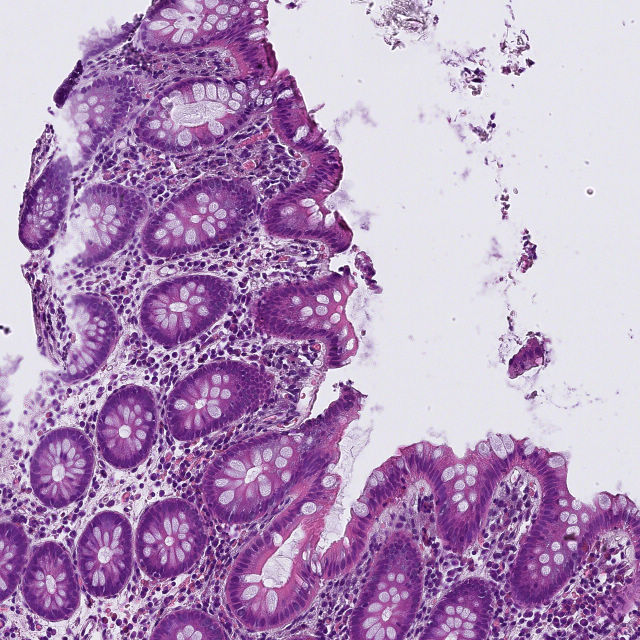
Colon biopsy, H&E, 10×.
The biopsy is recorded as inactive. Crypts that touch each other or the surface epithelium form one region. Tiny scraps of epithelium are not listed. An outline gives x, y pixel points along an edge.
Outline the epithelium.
(127, 75) (108, 73) (70, 91) (64, 106) (67, 119) (76, 129) (76, 158) (65, 154) (52, 162) (27, 191) (18, 238) (29, 251) (38, 252) (50, 244) (66, 217) (72, 176) (124, 124) (140, 92) (137, 83)
(92, 33) (84, 44) (85, 60) (135, 36) (161, 55) (226, 50) (235, 61) (235, 74) (191, 77) (167, 87) (138, 120) (138, 135) (155, 149) (187, 156) (222, 144) (253, 118) (268, 115) (279, 137) (308, 166) (298, 182) (268, 205) (267, 231) (281, 239) (320, 241) (337, 254) (350, 249) (352, 229) (328, 206) (343, 175) (342, 158) (308, 112) (295, 80) (278, 68) (268, 41) (269, 0) (160, 0) (130, 22) (111, 22)
(143, 195) (114, 183) (97, 183) (83, 192) (79, 204) (92, 224) (84, 248) (72, 258) (76, 266) (88, 269) (101, 264) (131, 239) (147, 209)
(254, 189) (240, 178) (208, 177) (192, 184) (151, 218) (142, 233) (144, 248) (153, 256) (177, 259) (234, 238) (250, 221)
(361, 251) (356, 255) (354, 265) (361, 272) (361, 277) (371, 291) (377, 292) (381, 288) (374, 278) (376, 274) (374, 264) (371, 258) (364, 251)
(97, 296) (79, 294) (69, 304) (80, 343) (77, 345) (72, 339) (61, 356) (62, 369) (58, 375) (66, 383) (93, 376) (107, 361) (121, 328) (112, 306)
(229, 283) (211, 275) (183, 275) (162, 282) (141, 305) (143, 330) (169, 348) (191, 340) (224, 315) (233, 298)
(273, 374) (265, 367) (233, 360) (212, 362) (190, 373) (166, 403) (172, 433) (184, 442) (197, 441) (238, 420) (269, 398) (275, 385)
(205, 471) (205, 501) (219, 521) (229, 525) (255, 520) (289, 495) (297, 495) (240, 553) (226, 585) (235, 615) (260, 631) (289, 623) (308, 608) (325, 581) (350, 570) (377, 520) (417, 484) (427, 485) (432, 492) (440, 538) (453, 550) (468, 548) (483, 529) (498, 485) (513, 470) (528, 472) (541, 493) (538, 515) (523, 536) (510, 571) (510, 590) (521, 605) (536, 607) (549, 601) (606, 533) (629, 538) (639, 588) (639, 507) (626, 493) (606, 490) (590, 503) (579, 501) (569, 490) (568, 464) (562, 454) (536, 445) (527, 436) (516, 438) (490, 429) (460, 457) (446, 444) (420, 441) (399, 446) (367, 479) (343, 536) (323, 553) (317, 551) (324, 516) (342, 482) (329, 466) (339, 461) (338, 443) (364, 404) (360, 391) (341, 383) (339, 397) (322, 414) (288, 430) (240, 441)
(357, 282) (343, 267) (318, 279) (276, 286) (255, 305) (256, 322) (283, 340) (321, 343) (326, 365) (331, 369) (344, 367) (360, 345) (346, 314)
(542, 341) (539, 341) (534, 337) (528, 340) (528, 343) (510, 359) (508, 372) (511, 378) (520, 376) (535, 366) (543, 363) (545, 346)
(71, 427) (51, 432) (40, 442) (30, 459) (29, 477) (33, 492) (38, 500) (52, 509) (65, 508) (81, 499) (94, 473) (95, 453) (92, 445) (81, 431)
(196, 509) (179, 498) (158, 502) (143, 514) (135, 533) (123, 515) (115, 511) (98, 514) (86, 526) (77, 547) (78, 566) (88, 591) (99, 598) (117, 594) (131, 575) (135, 556) (145, 573) (157, 580) (185, 573) (200, 559) (208, 539)
(137, 385) (115, 392) (101, 409) (97, 423) (99, 449) (107, 462) (120, 470) (142, 463) (158, 435) (154, 397) (150, 390)
(1, 523) (0, 603) (15, 591) (24, 569) (22, 592) (30, 609) (51, 622) (70, 618) (79, 606) (81, 589) (69, 553) (50, 541) (36, 547) (29, 556) (30, 544) (24, 531) (12, 523)
(151, 639) (226, 639) (224, 632) (213, 618) (194, 609) (185, 609) (168, 615)
(407, 533) (395, 532) (377, 557) (352, 611) (351, 639) (404, 639) (423, 593) (423, 559)
(489, 586) (479, 578) (455, 585) (434, 608) (419, 639) (485, 639) (493, 611)
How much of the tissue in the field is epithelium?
About 55%.